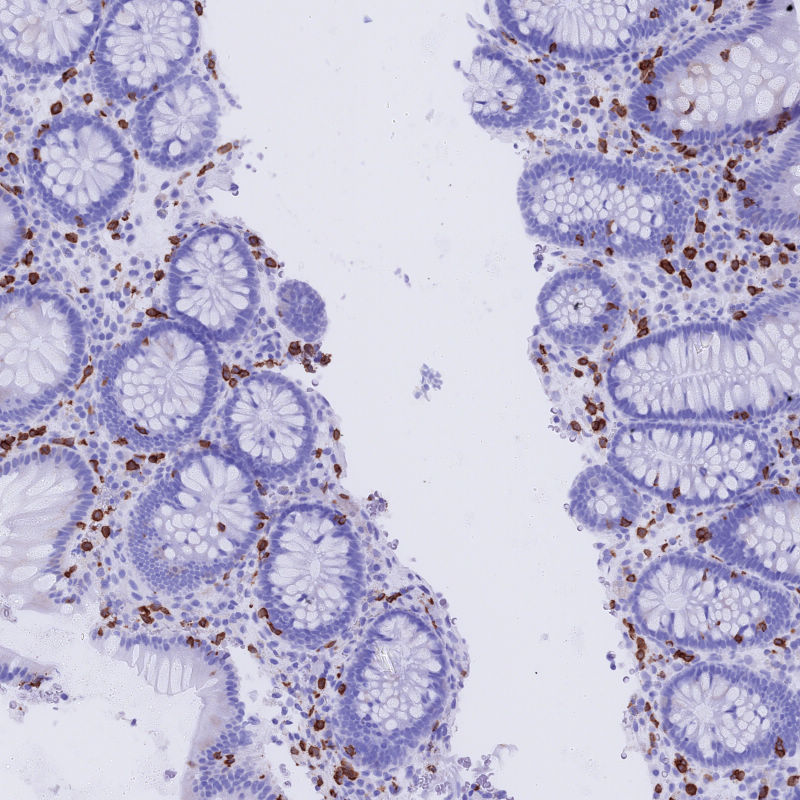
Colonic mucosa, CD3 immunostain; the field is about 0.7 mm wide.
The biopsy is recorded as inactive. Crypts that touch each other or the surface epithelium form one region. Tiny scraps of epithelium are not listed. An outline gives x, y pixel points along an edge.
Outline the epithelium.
0,59 25,76 55,76 75,67 100,26 102,0 0,0
75,112 35,132 27,144 23,171 53,214 72,226 88,227 112,214 128,196 135,161 114,127 97,116
116,0 94,52 94,84 107,101 141,102 134,138 150,165 192,166 215,146 222,116 211,84 185,73 200,41 191,0
475,48 469,69 463,72 475,85 468,98 469,115 474,123 492,132 519,131 534,125 550,106 540,77 498,47 485,44
501,22 521,41 587,63 616,56 659,35 685,11 689,0 496,0
743,0 741,26 698,37 646,74 627,100 629,116 675,145 782,133 774,155 737,184 732,207 753,232 799,238 799,22 791,0
0,183 0,274 15,263 29,236 23,205
227,226 205,227 170,257 167,303 181,321 140,330 101,366 97,419 112,444 175,452 213,411 221,381 213,345 239,340 261,302 254,256
518,180 526,230 563,248 662,259 685,243 693,225 685,188 651,167 564,151 534,163
58,291 28,285 0,293 0,425 37,419 79,380 90,324
287,377 248,376 221,411 226,447 192,450 139,499 127,552 151,591 188,593 236,568 264,528 260,481 294,477 312,459 313,410
287,281 280,288 276,312 290,332 306,340 314,340 328,327 326,305 305,283
589,265 557,274 537,301 545,333 556,343 576,349 593,348 613,338 627,312 623,292 614,279
799,284 731,321 634,339 607,360 607,395 632,422 612,436 606,462 574,481 569,513 592,533 615,534 640,519 641,492 687,509 731,507 707,529 723,565 681,550 639,576 626,602 655,642 744,651 793,627 790,598 731,568 799,588 799,484 762,488 774,454 733,423 799,415
44,444 0,462 0,480 16,475 3,489 0,512 9,488 24,485 15,496 18,505 0,519 8,530 0,539 0,596 8,601 20,595 21,610 71,620 75,613 83,615 91,603 101,601 94,573 77,573 69,563 71,547 87,527 99,488 80,453
298,503 277,518 256,593 260,615 273,634 296,646 316,647 344,631 357,615 366,568 359,540 343,516 319,503
90,626 89,643 101,655 136,667 157,695 175,694 173,669 180,671 180,692 195,688 201,703 180,799 289,799 254,745 261,719 245,711 242,678 229,651 179,630 130,632 100,622
408,609 376,619 341,688 339,738 356,764 373,770 403,764 448,698 445,643
0,645 0,685 8,685 30,695 39,695 46,689 56,697 62,695 63,687 55,681 61,675 57,665 41,663
661,693 662,729 704,768 760,764 799,743 799,693 767,671 701,663 674,676
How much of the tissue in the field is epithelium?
About 60%.